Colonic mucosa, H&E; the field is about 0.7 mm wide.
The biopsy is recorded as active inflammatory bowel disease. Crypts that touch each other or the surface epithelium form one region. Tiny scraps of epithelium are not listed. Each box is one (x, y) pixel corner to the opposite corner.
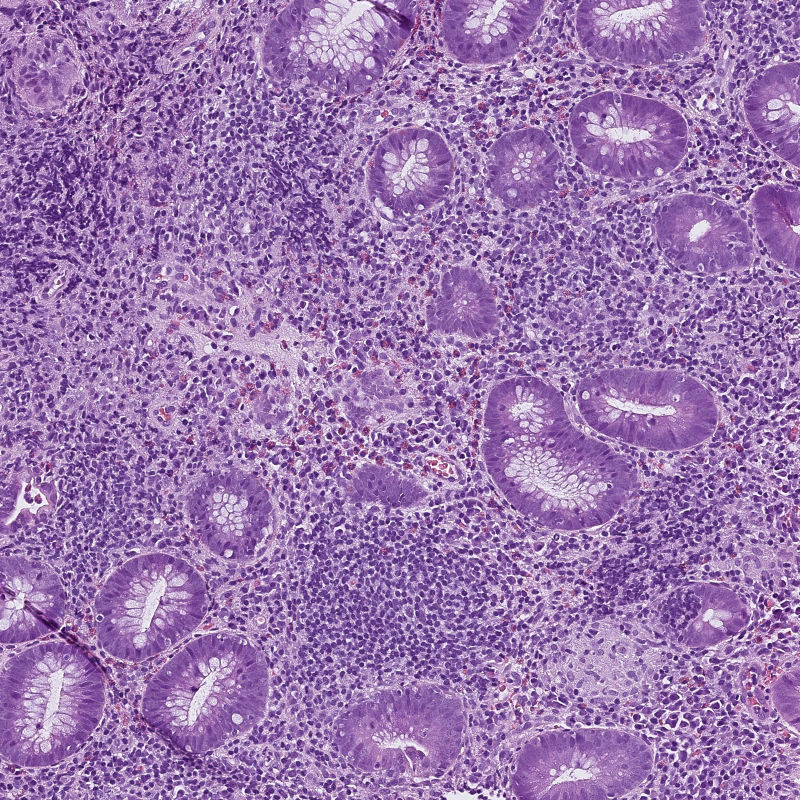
Epithelium makes up about 25% of the tissue, in 24 regions, 10 cut by the border.
Epithelium:
(16, 37) to (74, 109)
(261, 0) to (417, 98)
(441, 0) to (546, 65)
(570, 92) to (688, 187)
(576, 0) to (704, 67)
(744, 63) to (799, 168)
(367, 128) to (456, 217)
(487, 128) to (559, 210)
(654, 194) to (754, 274)
(752, 186) to (799, 273)
(426, 267) to (499, 339)
(482, 377) to (638, 532)
(577, 368) to (719, 452)
(0, 479) to (22, 533)
(187, 471) to (274, 562)
(347, 466) to (425, 509)
(0, 556) to (67, 645)
(95, 553) to (207, 662)
(142, 633) to (269, 755)
(658, 584) to (749, 648)
(0, 642) to (106, 768)
(335, 685) to (466, 780)
(510, 729) to (653, 799)
(773, 668) to (799, 732)